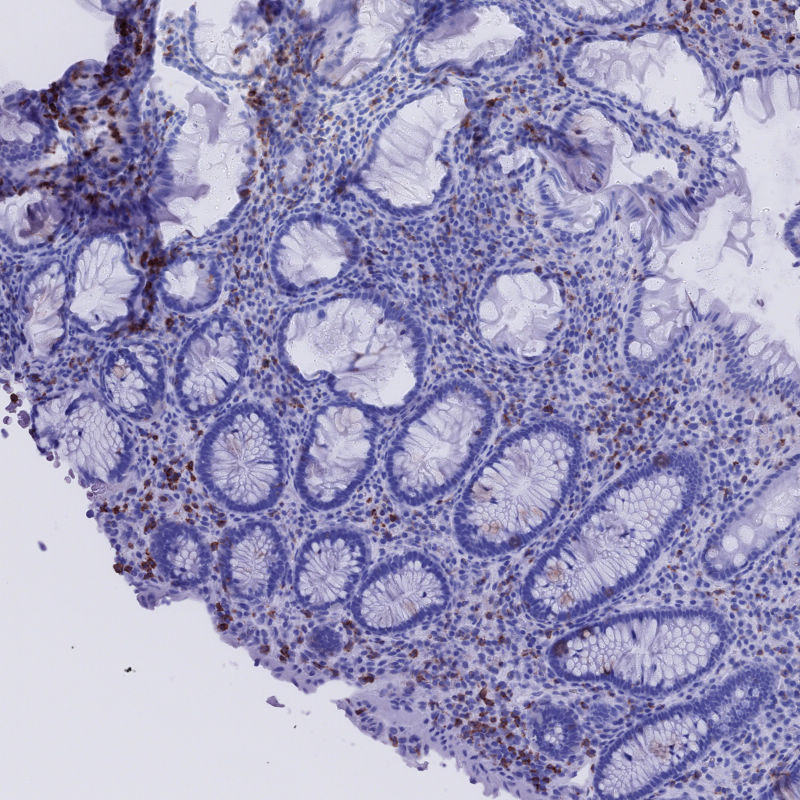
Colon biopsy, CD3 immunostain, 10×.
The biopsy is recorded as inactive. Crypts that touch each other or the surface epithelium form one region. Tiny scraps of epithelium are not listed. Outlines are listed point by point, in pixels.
Epithelium:
24,89 0,97 0,243 17,253 55,242 73,206 66,189 20,172 43,161 57,138
69,88 66,100 85,160 100,176 116,175 142,143 141,92 118,84
422,0 320,0 316,11 305,0 243,0 222,32 227,45 220,51 203,36 211,23 191,8 186,37 200,70 170,57 160,62 215,94 194,89 186,95 187,108 175,117 153,181 135,204 133,225 152,255 225,233 251,198 258,173 255,122 248,110 231,110 220,81 261,78 278,44 279,26 293,22 308,35 302,61 313,85 350,92 388,66 422,14; excluding 205,146 210,152 218,150 220,155 218,160 208,163 209,169 226,168 229,161 237,162 234,191 238,200 223,217 211,221 197,234 188,225 189,215 180,214 178,208 183,200 196,202 210,191 209,184 200,176 202,147
515,3 454,0 434,6 424,18 408,59 415,71 430,78 430,84 378,123 368,152 352,177 353,184 386,213 397,217 426,213 449,189 454,168 450,156 453,129 448,123 467,124 479,106 474,92 460,80 520,65 536,53 535,29; excluding 438,107 434,112 427,111 424,114 429,123 427,126 408,122 400,115 400,112 406,106 413,103 416,104 417,108 422,109 422,101 430,97 434,98 435,104; excluding 520,30 519,35 512,40 506,38 488,40 476,45 467,55 458,55 458,53 463,49 458,41 472,32 480,23 481,16 487,11 493,12 496,9 499,10 508,18 508,21
580,37 562,62 568,76 690,143 697,163 681,184 665,171 613,183 621,149 636,154 640,143 607,104 574,104 544,141 528,146 541,165 535,193 544,230 556,244 577,249 618,226 637,270 621,345 633,378 651,379 704,332 719,348 721,395 731,403 781,406 799,419 799,361 787,343 761,335 759,322 718,295 692,290 671,265 708,212 731,197 739,204 739,233 730,232 727,240 740,245 741,263 752,259 753,198 747,170 735,157 742,147 731,105 754,103 756,118 766,124 777,114 781,83 789,109 799,113 799,66 725,73 666,23; excluding 677,49 700,69 704,86 699,95 711,101 711,121 707,124 684,124 674,104 660,113 647,103 648,92 643,86 646,74 651,68 664,73 666,63
544,0 563,18 595,27 632,23 654,11 664,0 579,0 576,4 568,0
117,228 94,229 68,258 48,258 25,277 13,305 17,322 11,330 27,350 35,372 62,350 71,326 106,335 136,314 144,275
191,250 164,265 154,281 168,308 181,314 211,311 184,341 175,363 173,384 180,406 195,417 217,411 243,382 251,343 226,308 210,310 222,294 224,277 217,255
350,227 318,212 289,218 277,231 269,253 278,287 302,294 343,278 361,258 361,241
302,139 282,140 277,145 276,179 278,188 283,193 304,185 314,165 313,150
799,207 783,230 784,243 799,259
151,342 134,337 103,360 95,391 34,400 28,423 38,450 62,456 87,486 109,488 133,462 134,441 120,417 147,422 160,411 166,368
371,288 354,287 303,303 286,313 275,333 276,351 288,373 305,385 323,385 334,396 309,419 295,474 299,495 315,510 344,505 376,462 383,419 403,410 425,379 429,345 423,326 402,304; excluding 404,359 405,365 414,381 412,387 398,402 381,405 368,403 365,399 365,392 367,390 375,391 377,386 385,380 386,374 395,370 394,363 399,359; excluding 298,342 304,342 307,345 308,350 317,357 315,362 301,371 293,360 291,350
474,382 453,379 438,386 401,424 385,457 387,484 400,502 419,506 447,495 482,454 495,409
495,270 470,306 472,334 485,351 536,362 555,347 573,298 557,274 540,266
253,402 234,407 202,440 196,470 206,489 237,513 272,507 285,488 287,450 281,425
571,422 543,419 511,433 473,476 453,516 456,540 468,553 509,553 556,520 584,458
705,464 688,451 664,452 602,491 527,574 521,599 533,618 570,620 635,585 691,511
799,439 796,450 777,463 706,539 698,556 704,573 712,581 726,583 742,574 798,528
166,523 153,536 152,559 163,576 177,586 197,588 210,575 214,558 195,527 182,522
251,519 222,535 217,558 221,576 233,596 258,604 277,590 289,562 289,552 274,524
297,554 292,589 298,602 326,612 352,599 354,618 376,636 410,630 440,614 451,599 440,566 417,550 396,554 365,577 371,548 356,529 317,531
317,627 308,639 310,649 320,657 334,658 339,655 344,649 344,638 342,634 328,624
730,627 712,607 635,610 566,634 550,647 548,661 571,683 608,682 634,696 666,697 712,671 727,651
537,709 529,722 535,745 554,760 571,759 581,742 581,730 572,711 556,705
777,673 769,665 754,664 706,696 650,715 602,754 594,770 593,788 600,799 640,799 684,773 717,742 736,734 759,714 778,685
799,763 792,766 787,773 756,799 799,799
Epithelium makes up about 50% of the tissue, in 27 regions, 9 cut by the border.